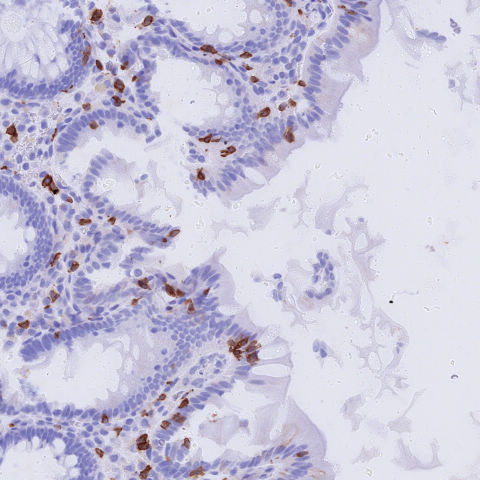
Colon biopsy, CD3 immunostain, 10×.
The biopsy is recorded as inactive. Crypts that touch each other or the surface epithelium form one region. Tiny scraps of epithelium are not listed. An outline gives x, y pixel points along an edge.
Epithelium:
(0, 0) (1, 94) (18, 101) (52, 102) (96, 72) (82, 0) (57, 0) (73, 10) (72, 16) (53, 10) (53, 0); excluding (8, 11) (12, 11) (14, 13) (11, 16) (16, 21) (15, 22) (18, 28) (22, 26) (27, 29) (24, 36) (20, 40) (10, 40) (1, 28) (1, 18)
(446, 39) (414, 24) (401, 3) (408, 0) (334, 0) (331, 26) (314, 41) (306, 56) (294, 107) (275, 115) (253, 97) (230, 58) (266, 54) (289, 39) (301, 38) (306, 28) (292, 0) (241, 0) (246, 19) (238, 26) (244, 32) (232, 34) (226, 42) (219, 39) (224, 30) (219, 26) (212, 33) (205, 27) (197, 31) (184, 20) (165, 16) (164, 22) (188, 46) (163, 33) (146, 32) (117, 50) (118, 67) (130, 80) (140, 111) (114, 106) (85, 112) (60, 134) (54, 146) (55, 159) (65, 167) (72, 151) (82, 148) (91, 137) (101, 140) (104, 130) (133, 140) (143, 137) (147, 145) (152, 145) (162, 135) (156, 121) (161, 112) (160, 96) (151, 90) (156, 58) (181, 59) (195, 64) (200, 77) (208, 82) (213, 74) (220, 78) (211, 88) (219, 113) (200, 125) (185, 123) (182, 129) (189, 137) (188, 160) (194, 166) (188, 175) (192, 188) (205, 198) (215, 194) (229, 208) (234, 201) (268, 184) (307, 139) (322, 141) (333, 135) (342, 98) (355, 78) (364, 81) (361, 60) (379, 43) (383, 4) (391, 17) (388, 28) (404, 48) (411, 50) (424, 43) (442, 48)
(0, 175) (0, 218) (5, 215) (10, 219) (17, 214) (14, 228) (23, 229) (26, 250) (16, 251) (12, 260) (0, 251) (0, 293) (27, 288) (52, 265) (58, 252) (58, 236) (53, 219) (37, 195) (12, 177)
(103, 148) (89, 161) (79, 191) (111, 229) (71, 289) (74, 304) (92, 317) (25, 343) (19, 389) (11, 392) (0, 371) (0, 414) (108, 425) (156, 399) (197, 354) (217, 349) (232, 359) (230, 370) (185, 399) (154, 431) (147, 453) (165, 479) (196, 479) (270, 465) (277, 471) (268, 479) (335, 479) (325, 435) (287, 395) (291, 376) (252, 371) (268, 364) (292, 369) (289, 342) (255, 324) (235, 300) (232, 276) (218, 255) (181, 280) (160, 269) (163, 261) (150, 254) (172, 247) (180, 228) (153, 221) (134, 202) (115, 205) (96, 186) (112, 174) (132, 180) (142, 198) (146, 184) (163, 188) (154, 169) (133, 178) (134, 164); excluding (272, 400) (264, 407) (253, 434) (252, 443) (263, 448) (252, 457) (227, 449) (220, 457) (208, 462) (198, 452) (193, 456) (189, 454) (191, 438) (170, 441) (180, 429) (190, 426) (195, 412) (208, 404) (219, 408) (226, 405) (224, 395) (231, 392) (238, 380) (244, 383) (247, 391) (262, 393); excluding (120, 345) (116, 349) (122, 357) (121, 366) (116, 371) (119, 377) (115, 391) (108, 390) (107, 398) (97, 399) (93, 405) (77, 407) (72, 402) (60, 405) (56, 401) (48, 401) (38, 392) (39, 388) (28, 380) (30, 372) (47, 366) (60, 348) (71, 359) (76, 353) (76, 345) (87, 350) (94, 343) (100, 343) (104, 351); excluding (125, 277) (116, 284) (101, 284) (97, 287) (95, 287) (93, 281) (87, 277) (88, 274) (91, 274) (95, 270) (111, 269) (116, 267) (123, 269)
(329, 252) (321, 249) (316, 253) (316, 261) (310, 265) (311, 271) (302, 268) (297, 260) (291, 261) (288, 267) (289, 271) (304, 274) (310, 278) (311, 284) (302, 291) (298, 286) (294, 286) (293, 293) (296, 300) (289, 302) (286, 296) (287, 287) (281, 279) (271, 293) (272, 299) (276, 302) (281, 302) (283, 308) (289, 312) (295, 312) (298, 306) (311, 311) (326, 305) (332, 305) (333, 297) (339, 289) (339, 279) (336, 277) (335, 270) (341, 266) (341, 263) (334, 259)
(0, 436) (0, 468) (6, 453) (24, 442) (27, 451) (49, 448) (56, 463) (65, 469) (63, 475) (58, 473) (54, 479) (101, 478) (100, 463) (96, 455) (71, 432) (30, 425) (9, 430)
(250, 422) (247, 418) (240, 418) (234, 413) (221, 418) (213, 414) (209, 415) (199, 426) (198, 432) (200, 436) (209, 438) (222, 446) (239, 432) (248, 433)
Epithelium makes up about 70% of the tissue, in 7 regions, 5 cut by the border.